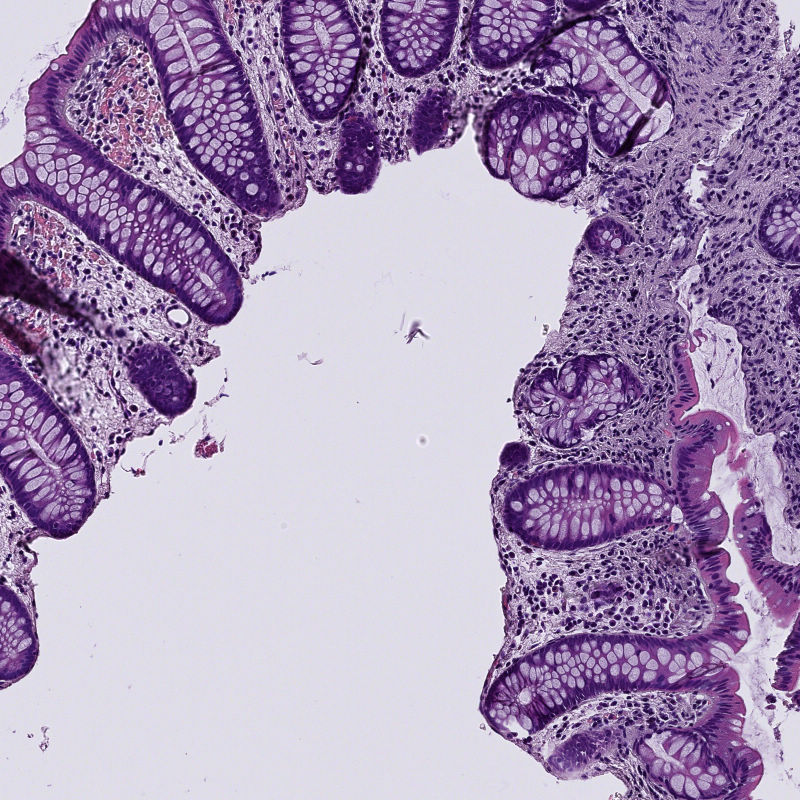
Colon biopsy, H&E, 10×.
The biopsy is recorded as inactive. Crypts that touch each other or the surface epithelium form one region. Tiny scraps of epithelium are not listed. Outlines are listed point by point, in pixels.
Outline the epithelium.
(97, 0) (65, 52) (30, 86) (23, 151) (0, 170) (0, 299) (47, 305) (44, 282) (10, 250) (15, 213) (37, 202) (205, 323) (226, 325) (245, 298) (234, 263) (199, 219) (80, 137) (67, 121) (67, 98) (111, 43) (141, 40) (191, 164) (238, 206) (266, 217) (282, 194) (245, 67) (212, 0)
(281, 0) (289, 78) (308, 116) (327, 122) (340, 115) (359, 85) (368, 56) (346, 0)
(362, 114) (355, 115) (343, 124) (336, 159) (335, 177) (341, 189) (352, 195) (363, 193) (372, 186) (381, 163) (378, 134) (370, 120)
(383, 0) (380, 39) (395, 72) (413, 79) (435, 70) (452, 49) (461, 0)
(445, 90) (430, 90) (414, 110) (409, 136) (419, 153) (435, 147) (448, 130) (452, 100)
(475, 1) (468, 37) (484, 67) (499, 71) (530, 57) (559, 93) (589, 103) (585, 110) (524, 92) (501, 99) (483, 117) (480, 140) (492, 176) (528, 199) (557, 201) (585, 185) (591, 140) (618, 158) (667, 134) (675, 96) (622, 25) (603, 15) (556, 24) (556, 0)
(568, 7) (577, 12) (591, 12) (606, 5) (611, 0) (563, 0)
(603, 217) (588, 227) (584, 242) (591, 253) (601, 259) (610, 260) (621, 255) (634, 240) (634, 236) (618, 220)
(789, 190) (777, 194) (766, 205) (758, 221) (758, 240) (772, 258) (799, 264) (799, 191)
(0, 351) (0, 473) (37, 528) (68, 538) (96, 507) (95, 467) (66, 414)
(138, 347) (127, 359) (127, 374) (131, 382) (158, 412) (169, 417) (184, 413) (196, 395) (194, 385) (164, 346) (144, 344)
(686, 334) (676, 338) (672, 348) (676, 389) (668, 417) (687, 435) (672, 460) (674, 486) (636, 467) (561, 466) (538, 472) (510, 491) (502, 518) (525, 543) (561, 553) (673, 524) (679, 509) (713, 605) (712, 621) (684, 638) (633, 633) (562, 636) (517, 659) (493, 683) (481, 711) (500, 734) (509, 735) (513, 723) (534, 734) (604, 694) (700, 693) (708, 706) (694, 727) (651, 727) (635, 738) (632, 749) (647, 777) (675, 799) (761, 799) (752, 793) (765, 766) (744, 738) (747, 709) (732, 665) (733, 656) (749, 640) (751, 625) (737, 599) (740, 586) (727, 574) (732, 558) (722, 544) (732, 531) (754, 585) (780, 627) (790, 629) (773, 683) (799, 708) (799, 565) (774, 556) (771, 526) (748, 482) (740, 485) (741, 501) (732, 516) (712, 489) (715, 461) (737, 443) (739, 435) (728, 416) (714, 410) (693, 411) (700, 388) (692, 359) (696, 345)
(632, 369) (613, 354) (600, 353) (544, 370) (528, 391) (528, 409) (545, 441) (562, 450) (574, 447) (587, 432) (631, 409) (644, 390)
(523, 444) (511, 442) (507, 445) (500, 457) (501, 465) (505, 470) (510, 472) (519, 469) (529, 460) (530, 450)
(0, 582) (0, 681) (14, 682) (32, 670) (40, 642) (27, 608)
(616, 732) (612, 729) (587, 730) (573, 735) (548, 758) (547, 769) (560, 778) (571, 774) (584, 777) (588, 767) (616, 748)
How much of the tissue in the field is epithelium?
About 45%.